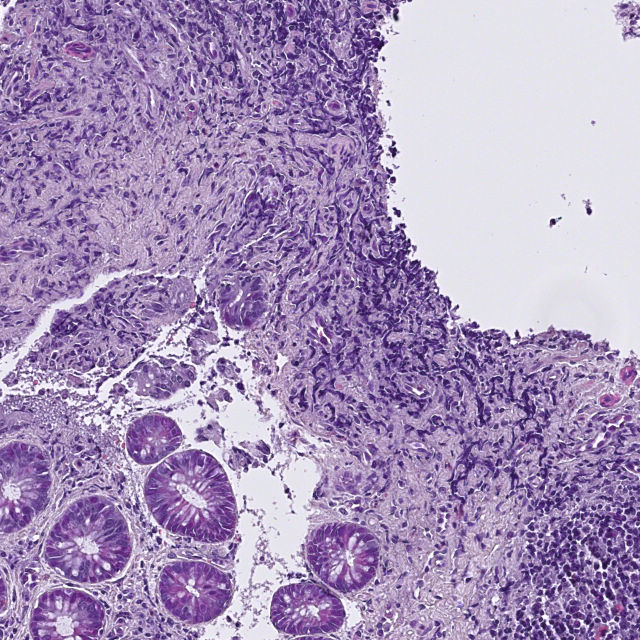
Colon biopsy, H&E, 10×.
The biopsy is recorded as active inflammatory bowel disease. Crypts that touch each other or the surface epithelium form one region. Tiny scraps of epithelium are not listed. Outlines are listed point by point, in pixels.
Epithelium makes up about 10% of the tissue, in 8 regions, 3 cut by the border.
Epithelium:
196,371 189,363 161,358 155,363 141,362 127,377 137,395 160,401 188,387 195,380
252,272 241,272 231,278 220,289 218,295 218,308 222,320 237,330 251,328 262,317 268,305 263,280
30,442 16,441 0,450 0,534 27,527 50,498 50,462
101,495 73,503 52,528 44,549 50,567 83,584 117,577 133,550 122,514
137,419 129,427 126,446 136,462 155,466 144,484 144,498 157,523 200,543 228,540 239,510 223,466 197,449 174,455 183,434 173,419 159,413
31,613 29,629 33,639 99,639 105,618 99,601 70,588 43,594
168,565 160,576 158,592 174,617 199,625 228,608 234,590 225,573 203,561 181,560
370,530 331,522 313,532 306,546 307,560 323,584 292,583 274,594 270,617 279,631 295,639 335,639 328,635 342,626 346,616 337,593 358,592 379,569 381,545